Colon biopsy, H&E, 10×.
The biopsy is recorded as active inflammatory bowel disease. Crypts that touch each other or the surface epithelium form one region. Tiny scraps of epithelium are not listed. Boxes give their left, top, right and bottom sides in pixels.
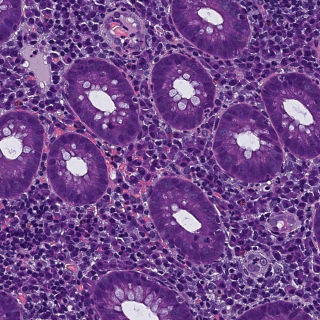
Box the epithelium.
left=0, top=111, right=45, bottom=198
left=0, top=0, right=22, bottom=45
left=65, top=59, right=140, bottom=145
left=152, top=54, right=215, bottom=130
left=172, top=0, right=250, bottom=59
left=213, top=73, right=319, bottom=183
left=47, top=134, right=109, bottom=205
left=149, top=177, right=225, bottom=264
left=0, top=292, right=20, bottom=319
left=92, top=271, right=193, bottom=319
left=238, top=301, right=313, bottom=319
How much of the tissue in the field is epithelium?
About 35%.